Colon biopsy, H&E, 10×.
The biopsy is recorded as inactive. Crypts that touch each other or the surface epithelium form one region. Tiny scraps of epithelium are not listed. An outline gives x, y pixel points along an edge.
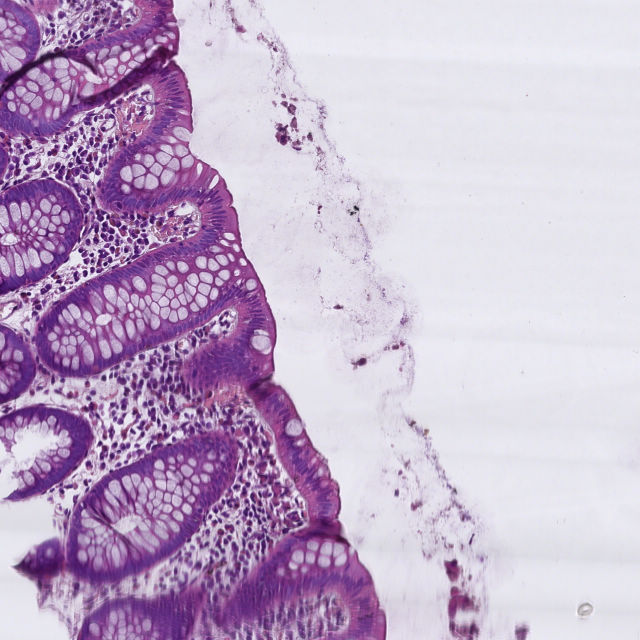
Epithelium:
(0, 0) (1, 128) (14, 136) (47, 139) (89, 109) (149, 86) (154, 117) (138, 138) (114, 154) (98, 198) (107, 209) (125, 214) (160, 213) (184, 205) (199, 213) (192, 237) (93, 278) (55, 303) (36, 327) (41, 359) (62, 376) (86, 379) (232, 310) (233, 330) (187, 360) (175, 389) (199, 399) (244, 393) (275, 436) (278, 458) (305, 501) (308, 521) (242, 581) (215, 621) (225, 628) (250, 625) (276, 611) (293, 613) (311, 597) (334, 595) (348, 611) (348, 626) (324, 639) (387, 639) (387, 619) (373, 578) (345, 537) (340, 493) (329, 465) (290, 396) (274, 379) (277, 323) (244, 251) (233, 197) (223, 177) (184, 137) (194, 129) (193, 100) (175, 59) (181, 35) (174, 0) (133, 0) (135, 23) (40, 57) (43, 36) (34, 14) (17, 2)
(64, 185) (36, 179) (0, 195) (0, 296) (42, 281) (69, 258) (85, 216)
(1, 323) (0, 404) (18, 398) (25, 393) (34, 380) (37, 371) (37, 365) (27, 342) (21, 334)
(88, 421) (44, 404) (26, 406) (1, 417) (0, 441) (7, 449) (16, 444) (20, 432) (33, 428) (58, 438) (53, 448) (42, 450) (29, 467) (14, 475) (18, 485) (9, 499) (14, 502) (26, 500) (64, 481) (81, 464) (92, 445) (94, 434)
(236, 442) (208, 432) (112, 471) (76, 506) (66, 548) (50, 540) (26, 554) (21, 569) (46, 580) (70, 574) (94, 588) (153, 569) (191, 539) (233, 481)
(210, 581) (202, 578) (154, 597) (128, 595) (105, 602) (86, 618) (77, 639) (190, 639)
Epithelium makes up about 55% of the tissue, in 6 regions, 5 cut by the border.